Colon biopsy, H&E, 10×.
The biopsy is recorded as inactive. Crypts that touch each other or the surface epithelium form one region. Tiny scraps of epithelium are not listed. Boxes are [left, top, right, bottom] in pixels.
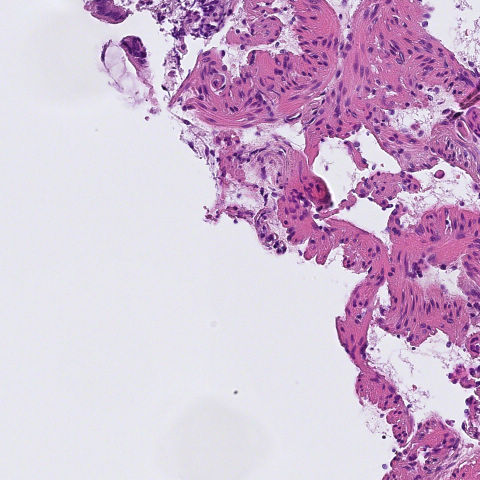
Epithelium:
[89, 0, 126, 23]
[121, 35, 149, 64]
Epithelium makes up under 5% of the tissue, in 2 regions, 1 cut by the border.